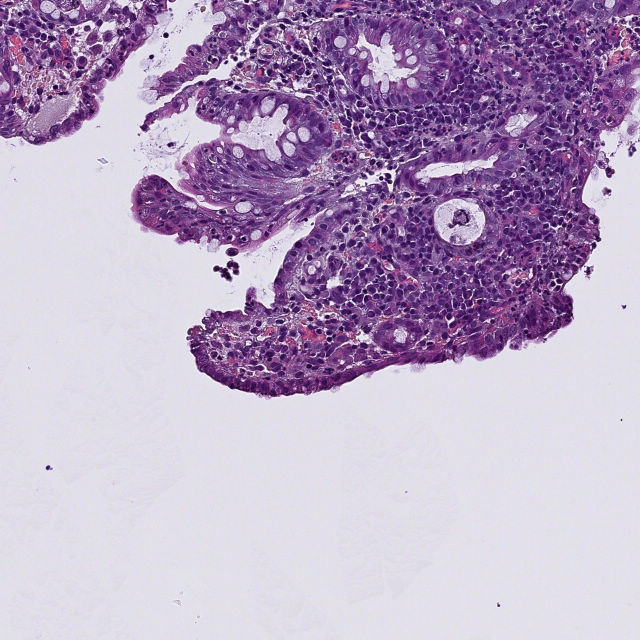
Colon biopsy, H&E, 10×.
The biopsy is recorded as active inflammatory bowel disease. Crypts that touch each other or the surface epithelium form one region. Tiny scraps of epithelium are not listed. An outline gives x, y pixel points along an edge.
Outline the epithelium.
176,0 147,0 134,28 127,32 105,61 82,84 75,110 62,124 54,124 43,130 36,128 30,130 17,109 15,89 18,76 13,69 9,47 0,31 0,135 6,138 22,138 38,145 53,141 60,136 67,136 77,130 84,121 99,110 103,90 107,83 121,71 130,55 148,40 159,16 167,10 170,3
31,0 39,16 53,27 73,27 95,20 108,0
212,0 212,12 221,11 222,22 201,44 192,45 174,69 157,80 156,97 171,99 148,113 140,127 146,131 155,119 185,110 187,100 195,96 196,115 218,125 220,135 185,157 181,166 185,176 179,189 161,176 145,177 133,194 134,214 147,228 177,235 182,242 198,244 206,238 241,252 255,251 287,224 302,224 311,217 314,222 309,233 287,253 273,282 274,300 269,307 258,300 256,290 251,287 242,309 226,312 209,309 201,323 187,331 187,344 202,372 232,390 269,398 314,394 392,365 460,362 465,356 486,359 506,347 519,351 525,342 543,339 571,323 573,300 560,290 546,289 540,301 534,300 502,325 486,326 461,339 430,344 425,349 422,347 425,333 418,323 406,317 390,319 373,336 389,356 365,360 343,373 264,381 233,375 218,366 208,354 207,336 224,323 244,323 278,311 287,301 301,265 329,241 334,230 348,217 360,215 386,200 391,192 386,183 379,182 341,198 344,188 356,176 324,179 304,175 327,152 333,134 323,117 301,99 275,91 226,93 219,87 222,80 214,78 190,84 232,54 246,39 249,29 272,16 282,2; excluding 284,115 282,120 283,131 275,142 275,147 279,153 276,158 271,157 264,148 253,148 234,140 234,137 241,132 241,127 249,125 256,118 263,120 272,118 278,113
322,29 326,54 353,89 376,106 428,103 445,82 450,52 434,29 365,15 343,16; excluding 360,38 363,37 368,43 379,48 390,46 392,48 395,68 399,70 407,69 409,73 405,77 398,77 395,80 391,80 389,74 386,72 383,74 380,80 377,80 375,67 373,64 374,59 371,51 365,46 358,45
546,106 518,103 502,115 491,135 450,142 405,163 399,170 400,179 411,190 440,199 431,211 429,223 444,251 471,257 498,241 499,225 494,212 463,188 490,186 511,176 518,164 511,143 530,136 546,116; excluding 439,204 453,198 472,198 484,214 485,223 480,236 466,245 454,245 443,240 434,225 434,211; excluding 497,157 497,159 492,163 491,167 482,168 480,170 472,169 469,170 466,174 462,172 452,175 430,177 427,182 423,182 422,178 417,178 415,176 417,172 431,163 442,162 448,165 450,163 464,162 468,160 487,160 490,156 494,155; excluding 537,115 537,117 528,124 520,134 515,137 511,136 504,129 508,118 511,115 517,115 519,113 522,114 523,108 526,109 526,113 529,115
466,0 493,17 503,17 519,10 530,9 540,0
575,13 593,18 639,16 639,0 576,0
639,53 623,65 606,70 593,81 596,88 587,99 584,115 588,123 596,122 600,127 612,130 619,127 630,113 638,96
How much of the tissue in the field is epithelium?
About 40%.